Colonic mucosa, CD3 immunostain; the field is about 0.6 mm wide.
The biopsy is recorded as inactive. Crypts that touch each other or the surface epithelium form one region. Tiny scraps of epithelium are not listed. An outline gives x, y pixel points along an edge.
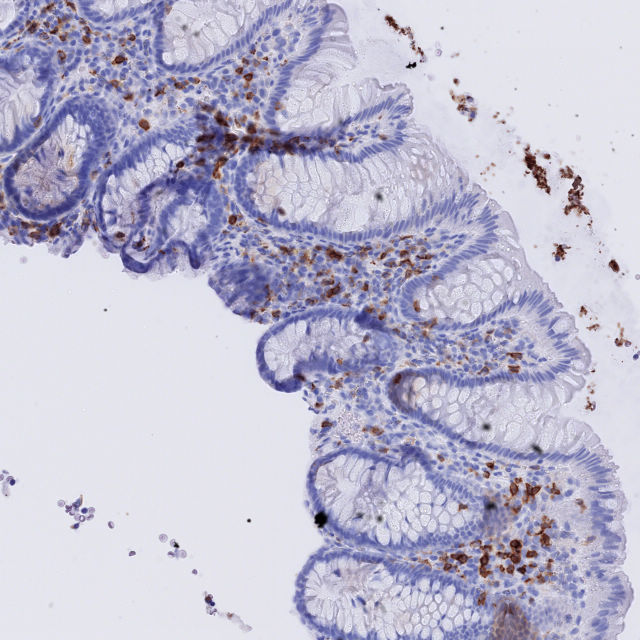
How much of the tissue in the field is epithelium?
About 60%.
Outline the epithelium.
26,44 0,57 0,154 40,131 5,169 4,187 17,211 47,220 87,196 115,136 117,118 102,99 68,101 43,125 58,82 51,51
32,0 0,0 0,40 9,37 23,25 30,12
76,0 82,14 100,25 151,11 154,57 172,74 218,66 279,22 298,25 302,45 279,70 263,114 267,136 234,172 237,200 261,224 343,244 431,227 476,234 438,269 402,289 402,315 444,333 521,316 552,359 533,371 512,367 476,377 437,367 406,369 388,382 387,396 405,416 469,450 577,472 587,504 587,573 596,589 587,635 618,639 633,600 621,568 628,500 599,436 548,413 560,401 559,388 567,402 583,388 590,351 575,317 514,245 519,238 512,217 418,125 408,87 367,78 353,86 353,112 347,85 338,96 340,75 330,59 351,67 358,60 344,9 327,0; excluding 372,186 375,205 368,212 368,221 359,229 342,230 339,226 340,216 336,211 342,207 344,199 347,196 361,196 367,185; excluding 298,163 301,166 301,173 306,177 310,185 316,184 321,192 318,200 324,204 324,211 316,220 313,220 309,215 297,216 297,213 307,203 307,197 301,194 303,187 302,180 298,179 296,181 296,190 294,192 296,195 301,196 301,202 295,204 290,212 284,207 283,201 279,196 271,192 274,186 282,185 289,175 296,173 296,165; excluding 382,123 382,131 378,136 356,150 329,147 329,144 336,137 343,134 353,125 370,121 380,121
202,114 145,135 99,179 99,237 134,272 199,270 211,257 225,200 219,184 192,165 219,147 222,132
211,280 216,293 231,309 241,314 283,293 274,274 252,260 226,263
394,330 372,310 310,310 281,321 263,335 256,348 261,377 280,392 292,392 316,372 357,375 397,359
307,476 321,528 389,553 461,547 495,534 516,513 510,503 438,470 412,445 386,452 342,447 318,457
295,582 299,614 333,639 541,639 574,621 565,601 522,604 429,565 320,549